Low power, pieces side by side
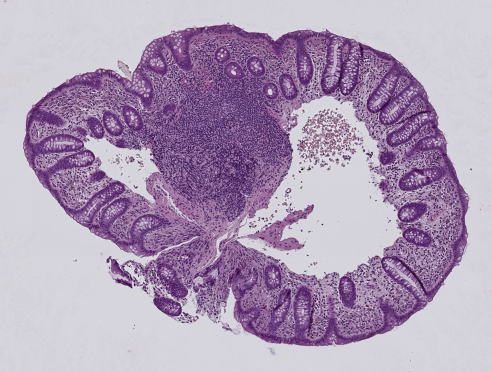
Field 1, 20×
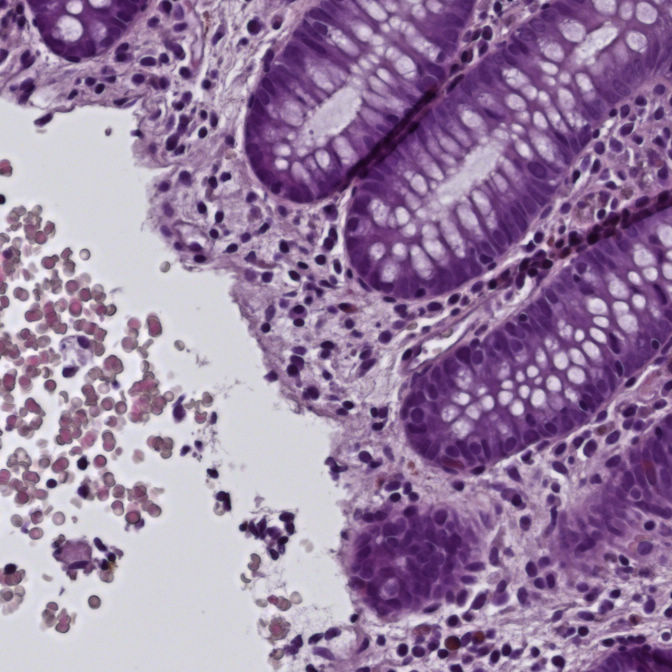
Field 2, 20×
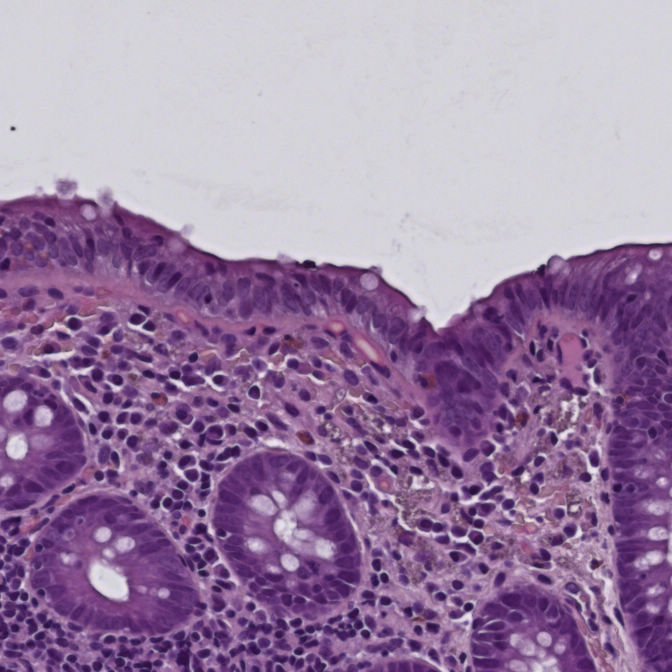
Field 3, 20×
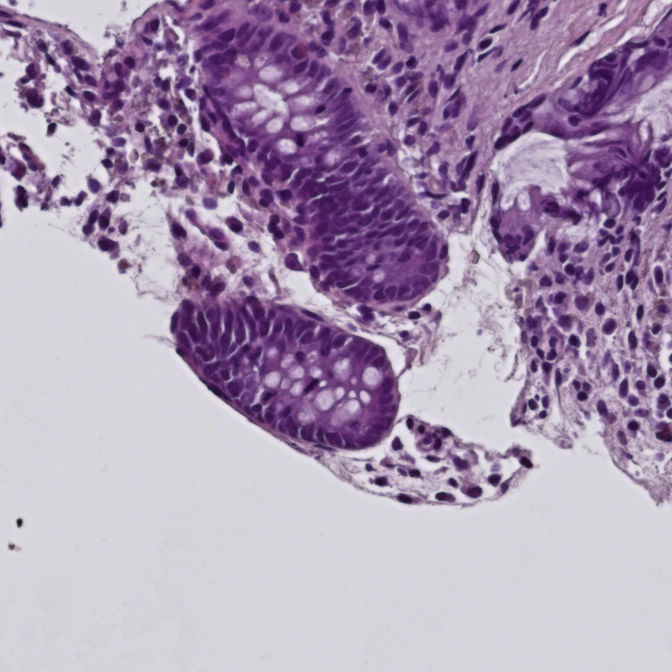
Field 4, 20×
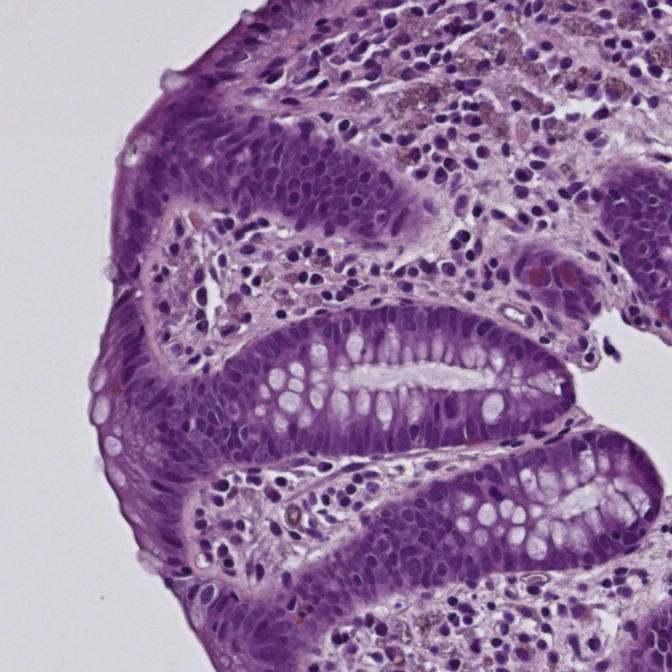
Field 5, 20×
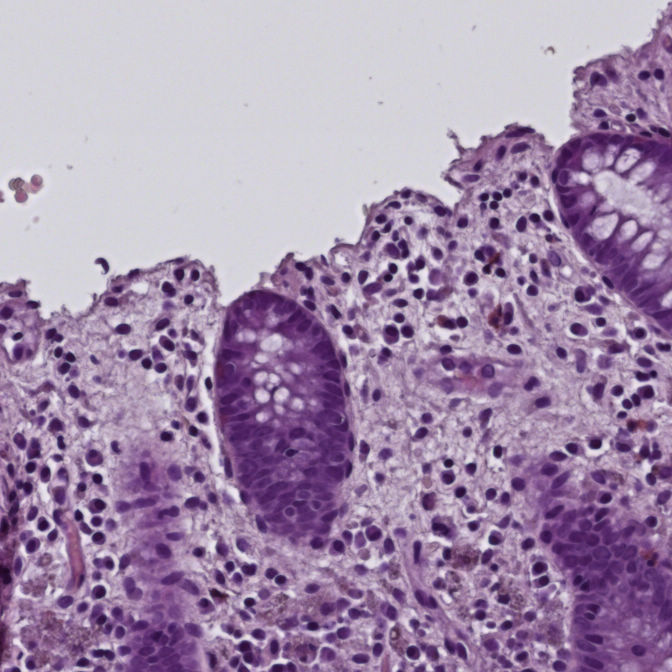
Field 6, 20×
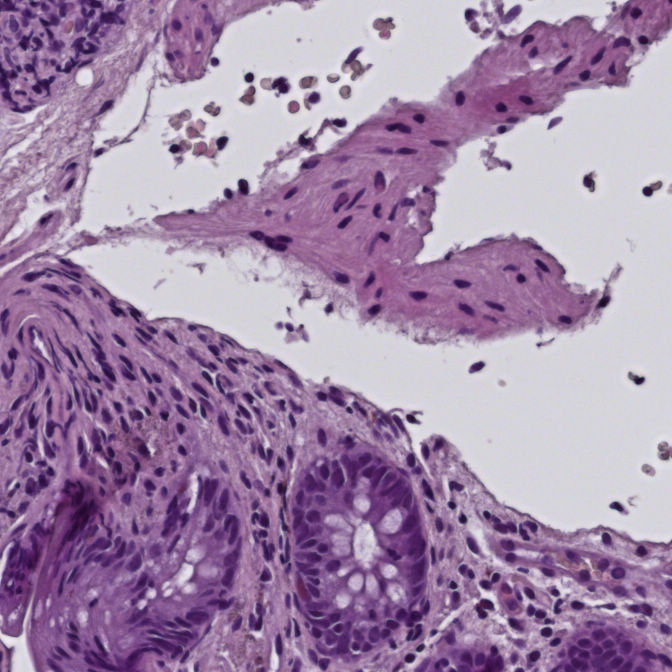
Endoscopic colon biopsy, H&E.
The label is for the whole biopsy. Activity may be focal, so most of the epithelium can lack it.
No active colitis: no neutrophils within the epithelium.